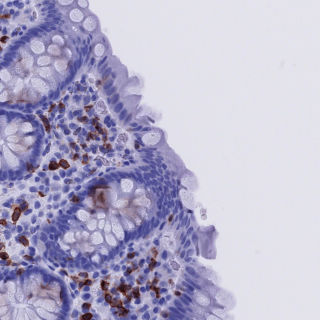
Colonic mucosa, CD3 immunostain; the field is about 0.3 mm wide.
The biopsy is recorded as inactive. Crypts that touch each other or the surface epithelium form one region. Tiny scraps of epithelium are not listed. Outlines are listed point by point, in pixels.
Epithelium:
33,0 38,24 0,58 0,184 22,178 40,161 44,130 30,112 57,99 83,73 96,79 141,162 92,181 41,229 44,260 97,270 134,241 164,234 182,270 162,319 223,319 214,313 222,291 196,259 215,258 217,232 199,226 183,204 181,181 193,174 164,131 151,125 154,115 141,115 141,97 128,92 139,79 113,55 87,0
0,270 0,319 15,319 9,294 17,303 29,305 32,311 29,319 68,319 71,299 63,280 41,267
Epithelium makes up about 55% of the tissue, in 2 regions, 2 cut by the border.